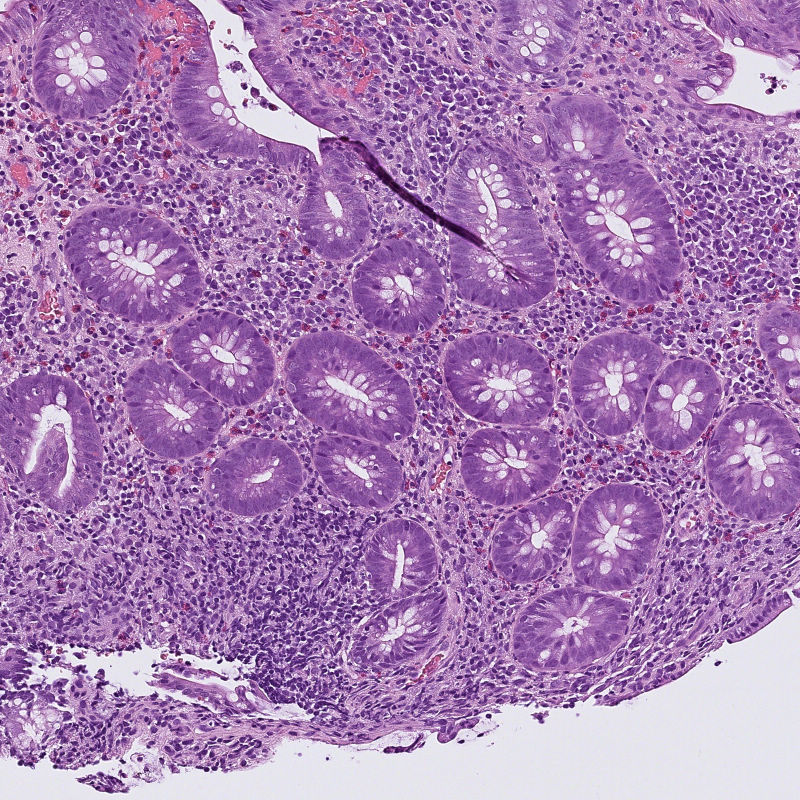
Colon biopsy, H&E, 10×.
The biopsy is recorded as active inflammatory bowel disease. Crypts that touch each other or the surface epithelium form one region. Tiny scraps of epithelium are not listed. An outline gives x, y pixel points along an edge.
Epithelium makes up about 40% of the tissue, in 20 regions, 8 cut by the border.
Epithelium:
0,12 0,54 34,35 32,90 50,112 72,121 105,111 123,94 152,12 162,4 181,9 187,25 171,102 186,139 213,154 294,173 304,185 298,227 322,257 349,258 365,242 371,223 359,175 378,173 379,162 349,119 322,100 319,88 298,80 279,46 280,18 309,0 221,0 246,23 255,43 249,56 269,90 327,133 318,140 318,155 262,135 236,116 221,85 205,17 188,0 14,0
491,0 498,16 495,52 505,68 520,75 538,75 562,60 577,32 581,0
558,99 520,130 519,146 551,174 568,237 615,296 640,306 668,298 684,267 665,194 602,101; excluding 605,215 608,213 613,213 628,225 633,240 629,242 614,233 608,227
656,0 665,20 685,41 693,58 691,67 674,83 689,109 713,119 770,129 799,126 799,110 770,117 735,104 712,103 698,93 707,87 718,95 727,88 735,72 735,62 723,50 726,42 740,41 753,52 799,70 799,0 745,0 769,23 767,29 750,24 708,0
69,226 65,259 82,292 101,308 138,324 162,324 201,297 193,252 159,218 102,205
389,241 355,273 355,306 383,331 402,336 426,332 444,310 443,276 427,251 407,240
481,142 463,152 448,179 443,223 451,274 465,299 510,312 554,289 556,267 513,155
23,376 0,389 2,450 46,506 78,512 94,499 103,476 102,439 91,407 63,377 45,372; excluding 50,405 55,406 59,410 64,410 71,418 70,436 73,443 72,455 74,459 72,462 72,465 74,470 72,473 70,484 66,486 62,491 60,490 60,484 67,473 67,467 70,457 68,450 68,444 66,440 65,427 62,423 56,423 45,434 37,451 36,464 31,472 29,473 26,472 26,465 30,459 32,447 38,438 38,429 40,425 40,420 43,413 43,409
244,319 227,312 207,313 189,319 174,331 171,356 205,392 173,367 154,360 144,362 130,375 124,393 127,412 136,435 148,449 165,459 185,459 201,453 221,427 222,415 210,394 243,408 269,390 276,372 275,358 264,338
304,337 285,359 288,394 306,418 339,433 319,443 315,466 339,497 367,509 386,507 403,474 385,446 411,433 417,417 408,385 354,338 339,332
480,333 449,349 444,377 453,398 467,413 485,422 521,427 512,432 479,431 462,457 461,475 468,490 506,507 546,490 558,476 562,456 557,441 534,427 552,407 555,385 548,363 534,347 508,335
581,350 572,366 571,393 597,433 615,437 642,422 655,447 679,452 708,426 722,390 706,363 681,359 663,370 659,348 624,332 601,336
776,307 760,323 760,346 778,383 799,405 799,313
277,440 239,442 213,466 208,489 223,509 249,517 273,511 298,493 303,482 300,462
643,489 607,485 596,490 578,513 568,501 552,496 512,515 497,531 492,557 507,580 519,584 539,580 558,566 571,545 572,569 586,586 554,590 523,611 513,633 513,653 521,663 540,671 569,671 607,656 627,633 629,605 597,591 633,586 656,554 664,520 657,502
749,403 734,408 708,444 706,470 729,510 765,522 789,516 798,506 799,433 774,409
0,638 0,756 33,769 56,745 67,745 76,730 65,688 69,681 60,678 49,684 43,678 28,684 36,659
405,519 382,527 368,547 368,579 388,607 356,633 350,655 360,666 383,670 414,660 433,646 446,624 446,593 429,587 438,564 433,541
799,587 793,588 789,593 781,592 757,604 735,623 728,633 727,643 730,645 741,642 766,627 792,606 794,597 799,601
148,683 151,687 174,693 179,691 182,695 204,703 226,716 261,713 269,704 259,680 250,679 246,686 232,690 217,683 206,684 202,682 204,679 216,677 225,682 227,676 223,672 190,667 180,661 163,661 160,666 162,671 154,673